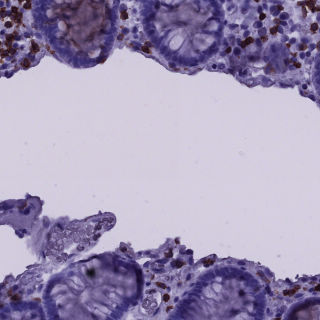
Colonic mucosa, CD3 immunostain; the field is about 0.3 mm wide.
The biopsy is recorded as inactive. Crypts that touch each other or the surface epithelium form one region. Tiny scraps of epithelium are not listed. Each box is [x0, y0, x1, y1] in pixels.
Epithelium:
[32, 0, 119, 68]
[139, 0, 224, 68]
[0, 253, 144, 319]
[167, 266, 267, 319]
[284, 296, 319, 319]
Epithelium makes up about 40% of the tissue, in 5 regions, 5 cut by the border.